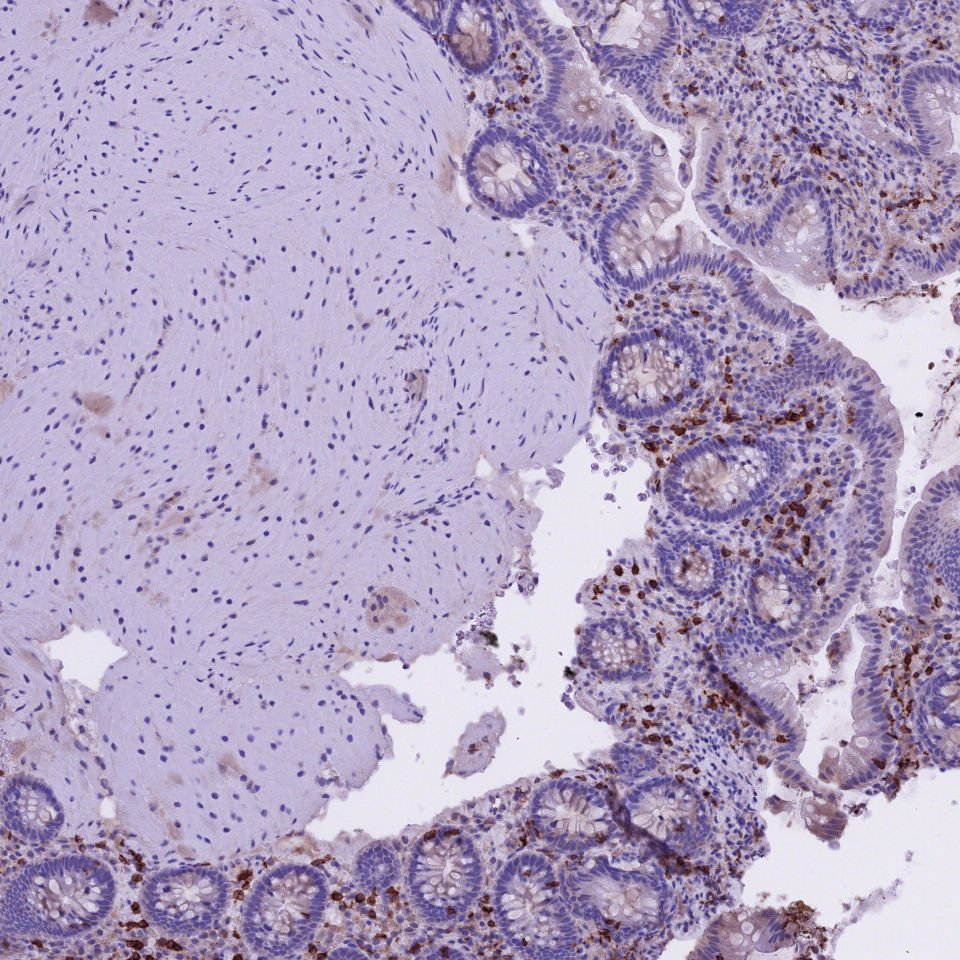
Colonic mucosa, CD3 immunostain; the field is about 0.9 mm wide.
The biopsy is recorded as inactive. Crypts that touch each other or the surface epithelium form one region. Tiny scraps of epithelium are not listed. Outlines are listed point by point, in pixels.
Epithelium:
(391, 0) (396, 7) (428, 30) (436, 30) (443, 23) (447, 0)
(455, 0) (447, 21) (447, 44) (463, 68) (474, 75) (484, 75) (496, 62) (500, 49) (495, 13) (488, 0)
(495, 126) (471, 144) (464, 159) (466, 183) (489, 212) (522, 219) (552, 197) (557, 187) (555, 167) (526, 136)
(508, 0) (524, 37) (544, 58) (545, 90) (536, 110) (542, 130) (557, 142) (626, 152) (634, 161) (635, 183) (598, 233) (608, 275) (632, 291) (679, 276) (715, 279) (748, 319) (783, 335) (782, 358) (757, 379) (759, 414) (812, 387) (844, 393) (845, 432) (863, 456) (863, 473) (840, 525) (842, 574) (818, 606) (803, 574) (760, 563) (747, 599) (761, 632) (733, 625) (718, 631) (710, 668) (715, 686) (752, 711) (766, 739) (763, 763) (797, 796) (806, 828) (834, 849) (846, 817) (825, 786) (862, 788) (890, 764) (895, 747) (889, 634) (876, 605) (875, 573) (891, 549) (894, 519) (904, 514) (895, 507) (896, 471) (907, 438) (873, 368) (759, 268) (807, 286) (834, 281) (845, 301) (881, 298) (958, 270) (959, 229) (936, 244) (897, 240) (874, 274) (838, 279) (832, 209) (816, 183) (793, 182) (760, 211) (739, 209) (729, 198) (723, 124) (669, 91) (680, 40) (671, 0) (554, 0) (569, 28) (556, 24) (540, 0); excluding (856, 630) (864, 645) (851, 695) (853, 735) (838, 749) (830, 748) (825, 752) (815, 779) (799, 758) (806, 743) (806, 728) (800, 712) (803, 698) (796, 697) (783, 678) (799, 663) (807, 662) (829, 638) (832, 643) (828, 656) (833, 666) (840, 668) (853, 649) (852, 632); excluding (693, 180) (695, 181) (695, 188) (691, 193) (691, 198) (694, 207) (713, 235) (724, 242) (724, 247) (712, 243) (701, 231) (688, 231) (682, 224) (678, 224) (675, 227) (671, 237) (664, 238) (659, 235) (659, 230) (666, 221) (682, 209) (684, 202) (682, 189) (687, 188); excluding (623, 95) (630, 97) (635, 106) (645, 118) (656, 128) (668, 129) (674, 133) (677, 133) (682, 139) (682, 146) (679, 150) (682, 156) (679, 165) (679, 171) (676, 175) (671, 167) (671, 158) (664, 140) (652, 131) (641, 129) (637, 119) (627, 108) (622, 97)
(680, 1) (691, 23) (710, 36) (741, 39) (760, 27) (773, 0)
(808, 49) (805, 53) (807, 69) (821, 84) (849, 93) (858, 93) (862, 89) (863, 76) (859, 64) (843, 49) (820, 43)
(838, 0) (848, 17) (869, 33) (899, 32) (909, 25) (909, 0)
(915, 67) (904, 77) (901, 86) (911, 139) (900, 139) (872, 121) (867, 121) (863, 130) (877, 148) (922, 162) (934, 184) (947, 196) (959, 200) (959, 154) (954, 149) (952, 116) (959, 115) (959, 73) (944, 65)
(695, 336) (654, 327) (612, 343) (596, 378) (606, 408) (627, 420) (655, 419) (678, 408) (706, 373)
(791, 454) (773, 440) (717, 436) (672, 458) (663, 478) (663, 495) (670, 507) (686, 518) (708, 524) (729, 523) (744, 516) (773, 490) (793, 462)
(959, 464) (928, 482) (901, 531) (893, 565) (903, 603) (920, 618) (936, 613) (944, 598) (959, 603)
(584, 623) (578, 631) (578, 660) (608, 682) (644, 683) (655, 670) (652, 647) (630, 622) (612, 617)
(664, 538) (655, 549) (657, 567) (671, 590) (695, 602) (723, 589) (732, 570) (731, 554) (712, 539) (687, 532) (676, 532)
(959, 665) (931, 680) (914, 723) (932, 755) (950, 768) (959, 768)
(111, 871) (85, 855) (63, 855) (23, 868) (1, 895) (0, 959) (11, 959) (26, 939) (75, 938) (111, 915) (118, 893)
(13, 776) (0, 793) (0, 812) (5, 821) (24, 839) (40, 843) (52, 841) (65, 823) (63, 806) (46, 783) (28, 775)
(223, 874) (204, 865) (166, 868) (145, 883) (140, 902) (158, 930) (189, 936) (206, 929) (227, 910) (231, 886)
(307, 865) (281, 865) (251, 890) (240, 930) (255, 952) (268, 957) (290, 955) (308, 945) (321, 929) (329, 886) (320, 872)
(485, 866) (470, 837) (458, 828) (441, 826) (416, 840) (405, 863) (392, 843) (374, 839) (359, 850) (351, 877) (364, 894) (378, 896) (392, 889) (405, 870) (416, 913) (432, 925) (448, 925) (474, 905) (485, 881)
(696, 788) (679, 776) (653, 775) (616, 803) (587, 783) (547, 779) (532, 798) (530, 827) (565, 861) (554, 867) (525, 853) (499, 874) (493, 906) (522, 959) (591, 959) (582, 950) (578, 918) (625, 937) (655, 934) (669, 915) (670, 886) (659, 873) (627, 867) (635, 852) (599, 849) (622, 829) (666, 856) (695, 860) (712, 832)
(422, 959) (468, 959) (457, 949) (443, 945) (431, 950)
(801, 928) (787, 913) (772, 908) (726, 910) (707, 926) (686, 959) (749, 959) (757, 953) (772, 953) (792, 945)
Epithelium makes up about 25% of the tissue, in 22 regions, 13 cut by the border.